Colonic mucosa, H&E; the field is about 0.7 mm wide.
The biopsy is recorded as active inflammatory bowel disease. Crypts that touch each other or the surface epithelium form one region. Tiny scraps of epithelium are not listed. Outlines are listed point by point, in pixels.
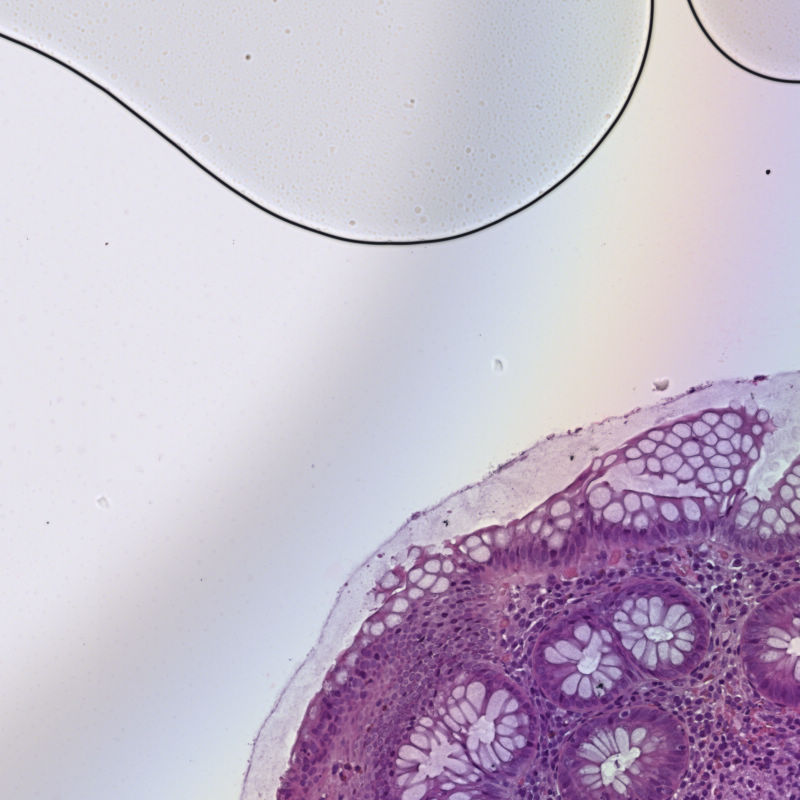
Epithelium makes up about 30% of the tissue, in 4 regions, 3 cut by the border.
Epithelium:
799,456 767,498 752,495 772,421 763,409 709,408 596,457 521,518 443,552 412,545 410,564 376,582 380,605 309,704 276,798 318,799 345,764 350,799 511,799 540,723 487,661 504,629 506,580 599,573 620,549 684,541 797,558; excluding 605,476 619,467 625,467 629,475 634,478 648,477 660,480 672,478 678,485 692,486 693,492 687,495 665,495 629,488 617,489 605,479
705,611 671,582 631,580 557,622 538,642 533,671 561,707 600,709 648,678 696,666 710,644
751,613 741,632 740,649 746,672 760,692 799,710 799,586
682,725 651,707 593,719 571,737 559,760 564,799 669,799 689,763